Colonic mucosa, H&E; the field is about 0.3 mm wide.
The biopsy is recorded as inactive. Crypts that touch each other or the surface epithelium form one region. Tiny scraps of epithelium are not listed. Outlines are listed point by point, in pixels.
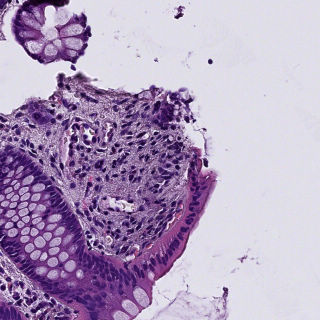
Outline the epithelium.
23,4 12,21 12,32 32,59 46,65 60,61 76,63 86,53 92,33 86,15 72,15 57,25 50,37 45,31 46,8 58,11 66,5 66,0 29,0
1,151 0,247 36,286 70,305 76,319 139,315 187,248 216,183 200,160 192,162 180,216 150,248 120,259 86,243 72,207 41,166 16,149
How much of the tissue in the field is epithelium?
About 40%.